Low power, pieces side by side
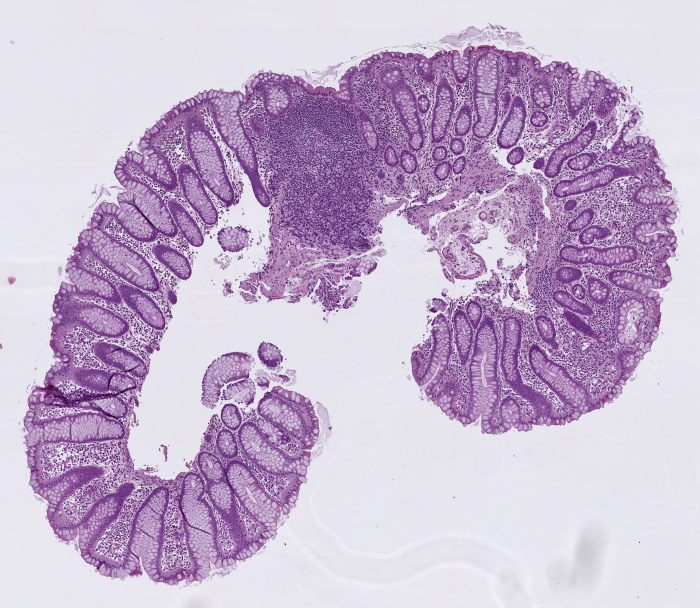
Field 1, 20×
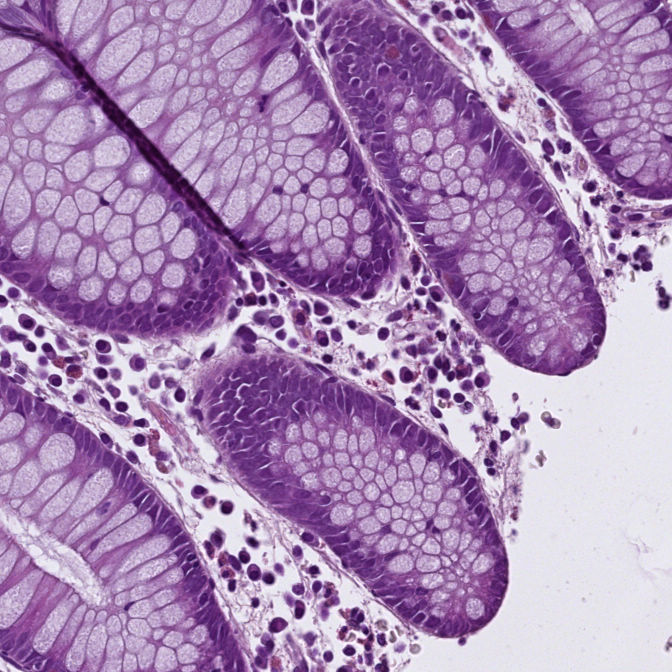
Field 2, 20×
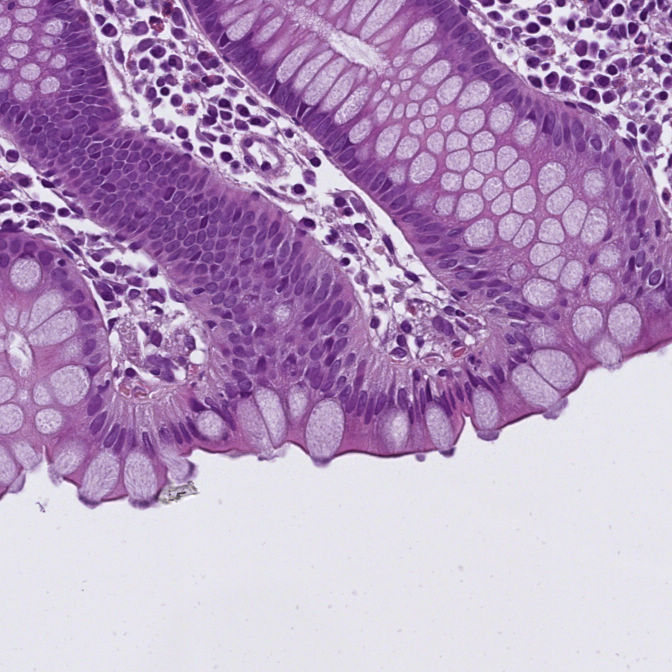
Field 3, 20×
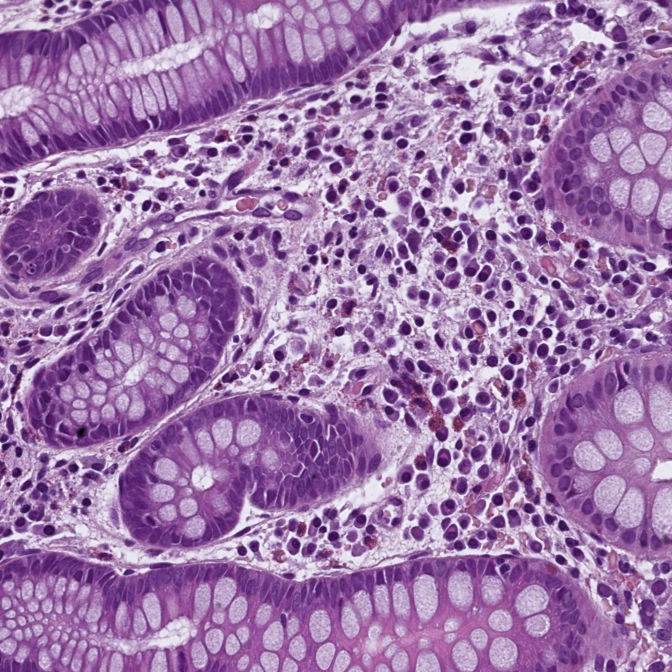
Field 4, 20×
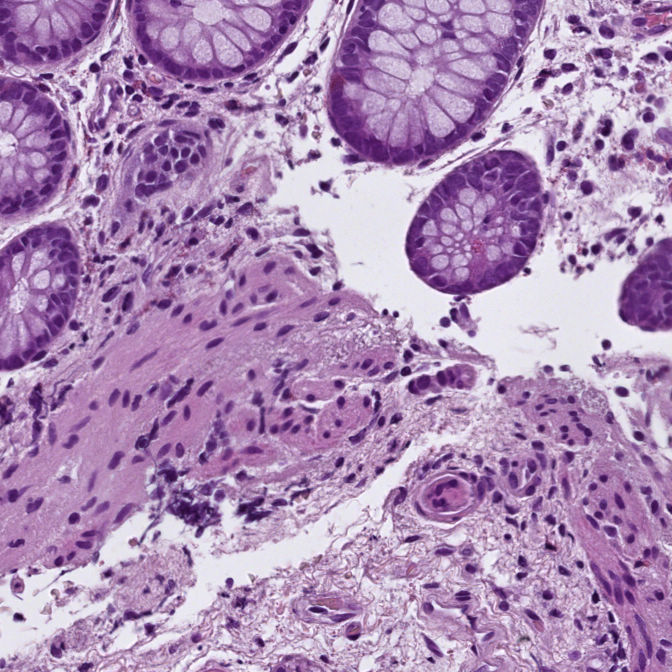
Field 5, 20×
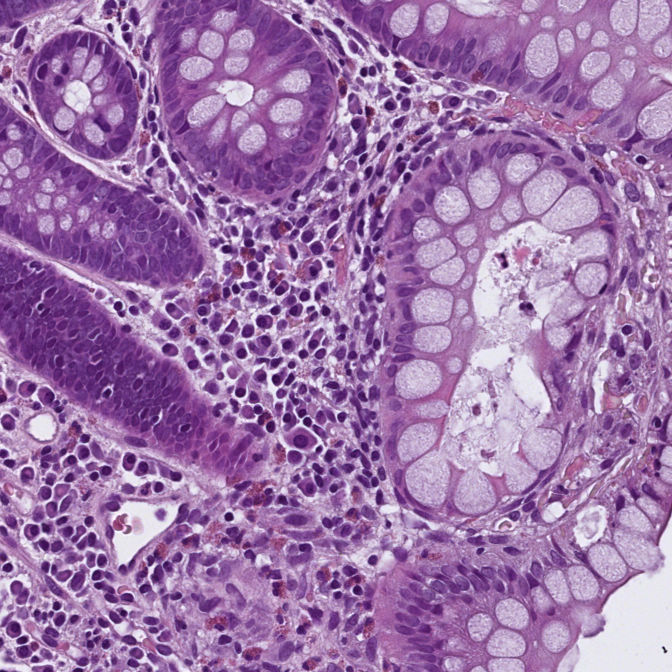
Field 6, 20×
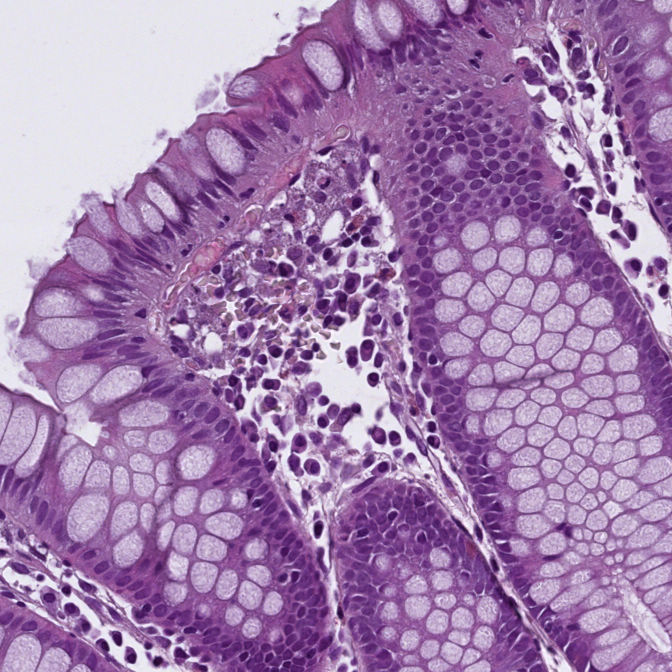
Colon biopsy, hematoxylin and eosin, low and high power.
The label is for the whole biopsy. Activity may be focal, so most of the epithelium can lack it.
Inactive: the epithelium is free of neutrophils.